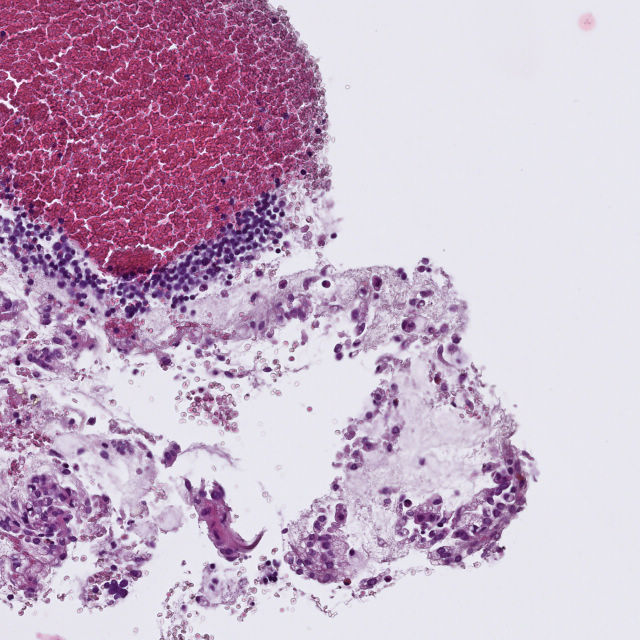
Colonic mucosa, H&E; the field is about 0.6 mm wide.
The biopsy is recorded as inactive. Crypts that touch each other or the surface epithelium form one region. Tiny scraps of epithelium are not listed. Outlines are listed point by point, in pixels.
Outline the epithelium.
(185, 478) (184, 484) (189, 494) (190, 503) (195, 506) (199, 514) (198, 519) (200, 521) (206, 521) (209, 531) (208, 536) (218, 548) (219, 552) (229, 561) (236, 558) (243, 558) (245, 556) (244, 553) (253, 548) (261, 536) (259, 535) (251, 544) (247, 545) (243, 539) (229, 529) (229, 511) (231, 509) (224, 502) (224, 491) (222, 487) (215, 481) (210, 491) (211, 498) (207, 499) (203, 480) (201, 481) (201, 487) (195, 491) (190, 482)
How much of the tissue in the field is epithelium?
Under 5%.